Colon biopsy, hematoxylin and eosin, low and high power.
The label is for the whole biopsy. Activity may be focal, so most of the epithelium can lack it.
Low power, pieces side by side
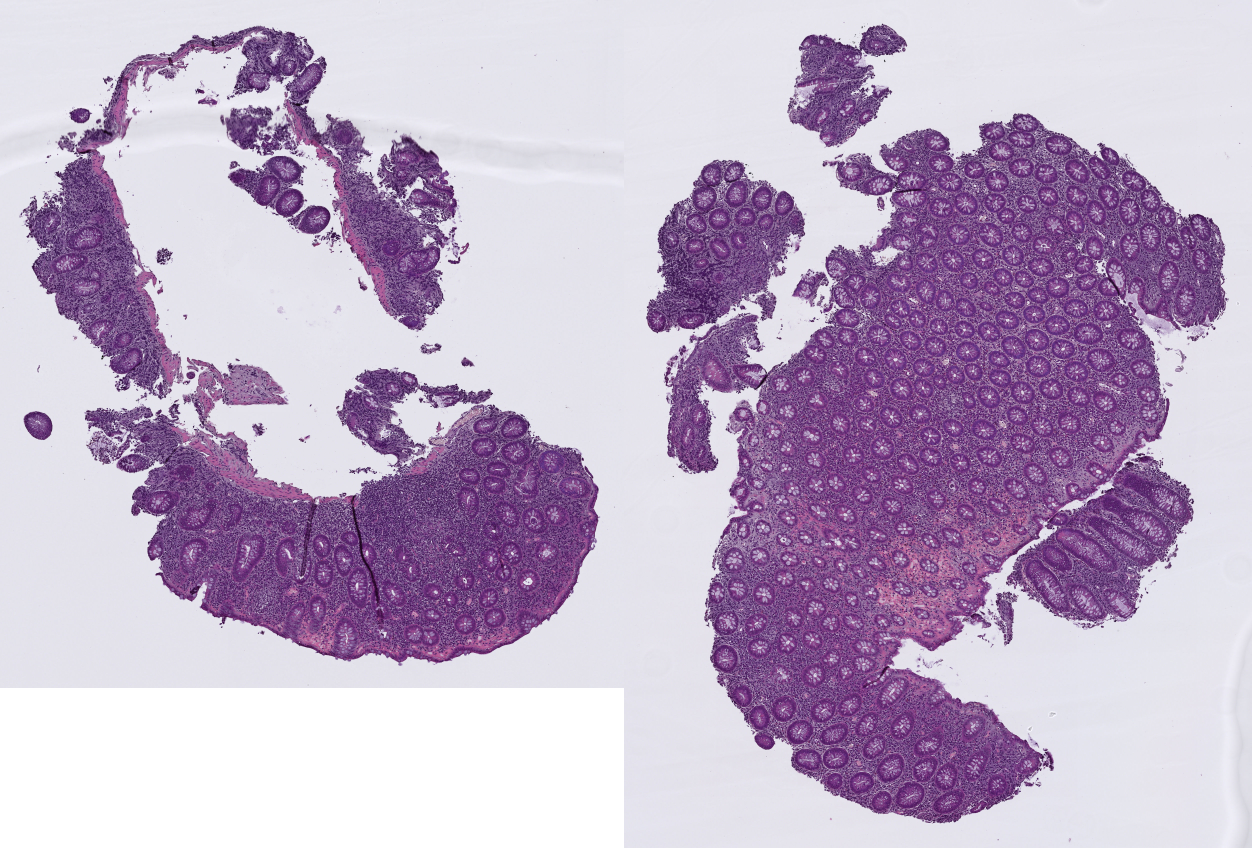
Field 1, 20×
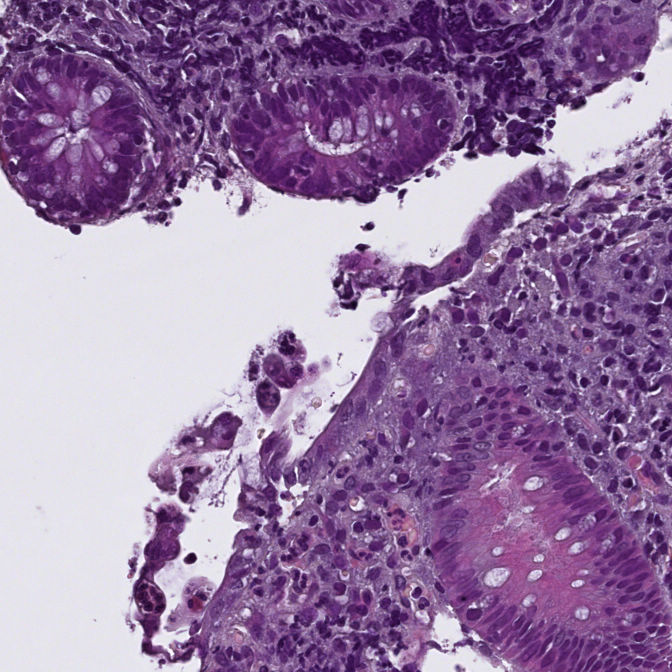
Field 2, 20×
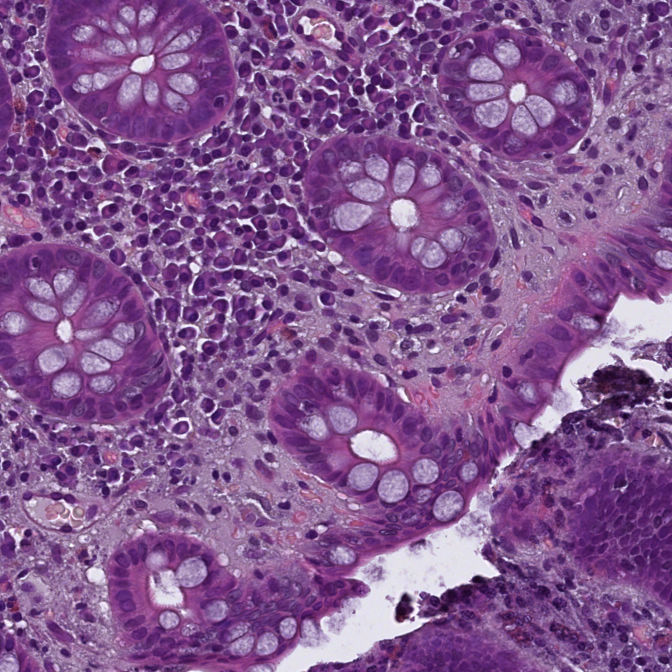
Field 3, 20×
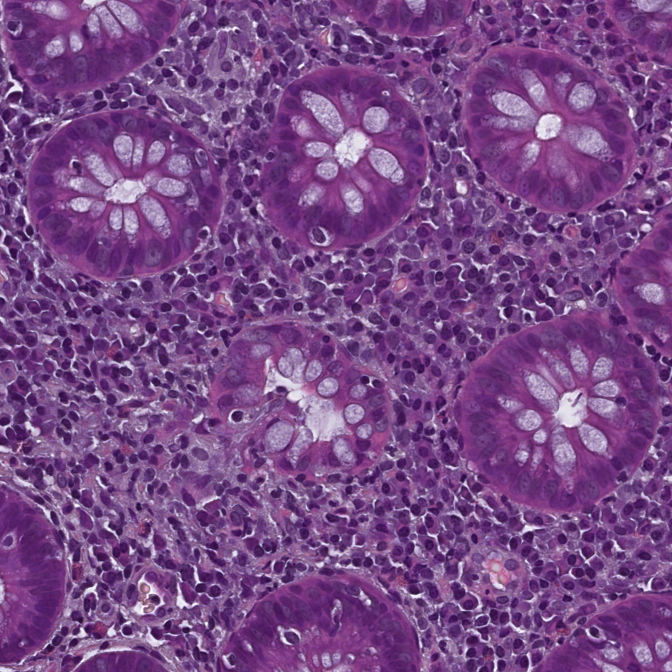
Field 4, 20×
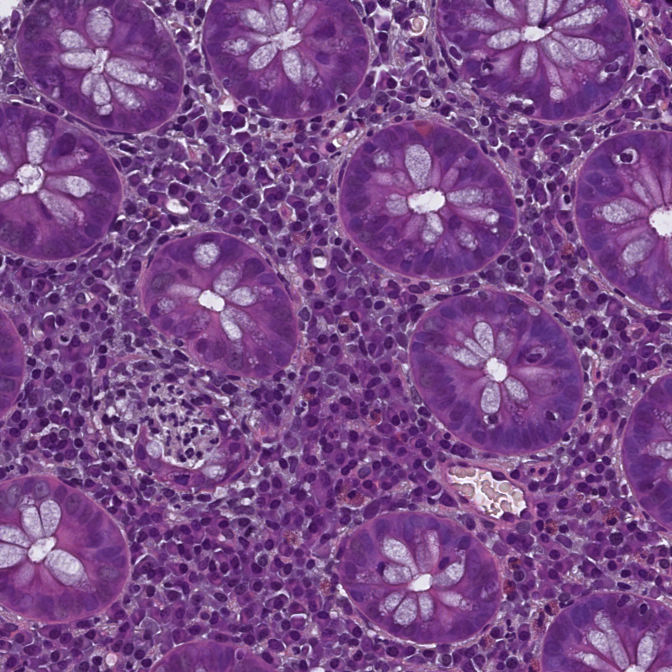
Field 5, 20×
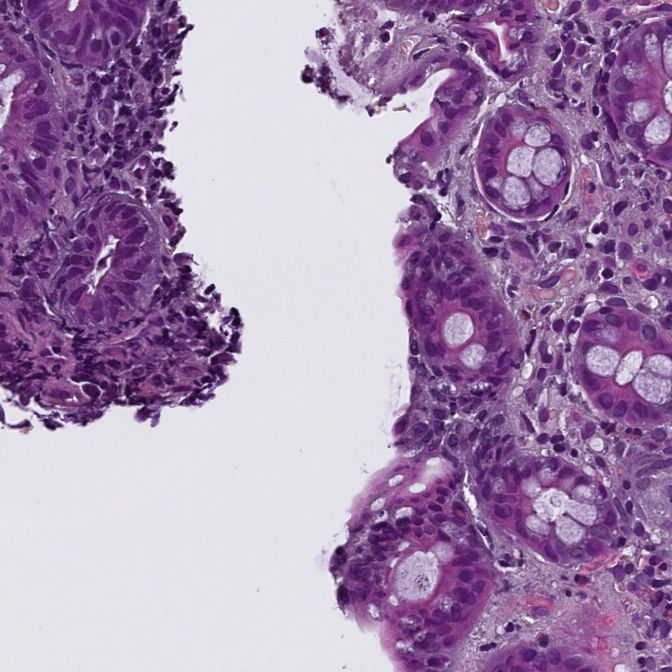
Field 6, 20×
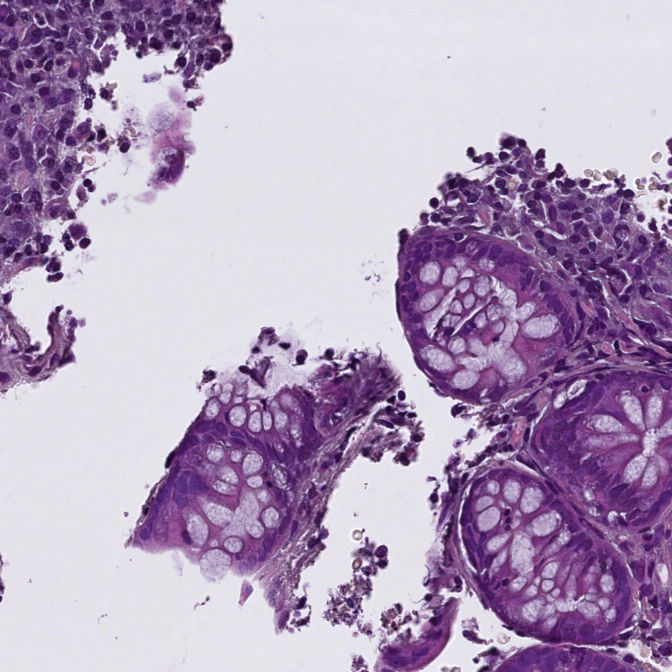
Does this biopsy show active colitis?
Colonic mucosa with active inflammation (intraepithelial neutrophils), in inflammatory bowel disease.